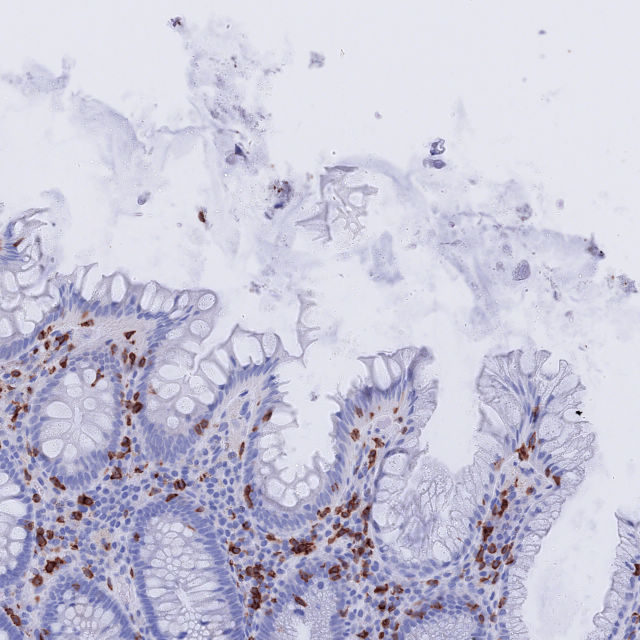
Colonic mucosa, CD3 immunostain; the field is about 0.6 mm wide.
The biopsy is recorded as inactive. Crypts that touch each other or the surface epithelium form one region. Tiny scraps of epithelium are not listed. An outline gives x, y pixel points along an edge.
Epithelium:
(0, 222) (0, 363) (15, 362) (61, 325) (100, 334) (55, 369) (33, 402) (32, 453) (56, 486) (82, 491) (120, 457) (125, 379) (135, 364) (141, 374) (133, 412) (143, 458) (155, 465) (181, 462) (235, 395) (244, 389) (255, 392) (243, 497) (258, 523) (282, 535) (302, 531) (329, 513) (345, 489) (361, 432) (388, 414) (401, 432) (380, 459) (368, 516) (380, 558) (403, 577) (426, 579) (465, 559) (512, 458) (529, 463) (552, 482) (552, 489) (528, 511) (500, 577) (496, 639) (530, 639) (519, 614) (527, 599) (526, 575) (559, 512) (579, 492) (598, 450) (597, 434) (582, 418) (586, 386) (580, 378) (573, 379) (571, 363) (561, 359) (556, 371) (545, 370) (551, 356) (546, 349) (534, 353) (528, 368) (519, 348) (489, 356) (475, 390) (482, 403) (476, 432) (491, 443) (481, 445) (473, 461) (454, 473) (427, 454) (428, 446) (420, 447) (439, 393) (439, 380) (427, 380) (423, 374) (435, 360) (431, 349) (410, 345) (362, 355) (359, 360) (367, 375) (353, 380) (344, 395) (337, 391) (332, 397) (339, 406) (330, 415) (333, 461) (316, 453) (302, 476) (287, 481) (281, 476) (285, 470) (276, 465) (286, 455) (282, 431) (299, 425) (297, 411) (284, 400) (288, 393) (279, 389) (285, 383) (277, 371) (285, 363) (301, 364) (304, 359) (291, 354) (278, 334) (237, 324) (196, 363) (196, 354) (185, 345) (195, 342) (204, 348) (222, 308) (215, 291) (132, 281) (125, 273) (126, 290) (118, 301) (112, 298) (114, 272) (103, 275) (86, 298) (84, 284) (95, 265) (76, 266) (68, 274) (57, 270) (62, 252) (42, 241) (37, 229) (45, 223) (34, 217) (47, 208) (30, 208); excluding (159, 371) (165, 365) (181, 365) (187, 370) (194, 370) (196, 375) (203, 380) (203, 384) (197, 387) (192, 387) (184, 378) (168, 379) (163, 377); excluding (236, 337) (246, 336) (254, 338) (259, 343) (262, 358) (255, 362) (251, 361) (247, 365) (241, 365) (233, 350) (233, 340)
(0, 441) (0, 504) (13, 500) (23, 508) (21, 514) (1, 515) (3, 529) (0, 531) (0, 588) (4, 588) (23, 578) (31, 564) (34, 547) (34, 501) (22, 473)
(142, 508) (128, 553) (155, 639) (246, 639) (243, 597) (206, 513) (173, 494)
(0, 609) (0, 639) (25, 639) (21, 631)
(43, 602) (41, 631) (46, 639) (140, 639) (115, 598) (80, 574) (59, 577)
(344, 570) (333, 561) (320, 560) (289, 576) (263, 613) (255, 639) (297, 639) (300, 624) (307, 629) (307, 639) (347, 639) (349, 584)
(488, 618) (475, 599) (443, 592) (409, 611) (386, 639) (487, 639)
(639, 517) (632, 518) (621, 512) (615, 514) (619, 538) (615, 569) (603, 608) (592, 619) (594, 630) (586, 639) (618, 639) (634, 605) (639, 584)
Epithelium makes up about 55% of the tissue, in 8 regions, 8 cut by the border.